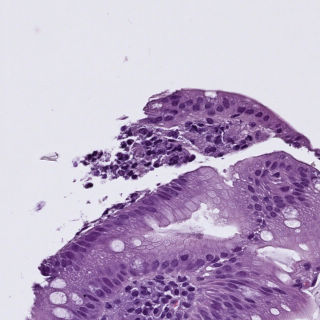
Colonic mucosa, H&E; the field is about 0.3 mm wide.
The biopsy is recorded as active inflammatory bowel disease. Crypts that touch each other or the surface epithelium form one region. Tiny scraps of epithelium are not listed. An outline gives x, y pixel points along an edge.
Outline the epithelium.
144,108 147,123 155,126 172,126 189,118 240,120 257,128 268,129 275,137 295,149 306,149 311,145 306,135 268,107 236,92 180,89 161,94
319,170 275,151 237,163 228,177 211,166 179,175 46,260 32,319 97,319 130,281 175,274 199,285 186,319 307,316 319,276; excluding 236,228 236,232 229,237 209,236 200,232 177,232 174,238 161,237 167,227 189,219 195,212 201,209 202,204 209,210 217,212 216,219 226,226
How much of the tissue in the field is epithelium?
About 65%.